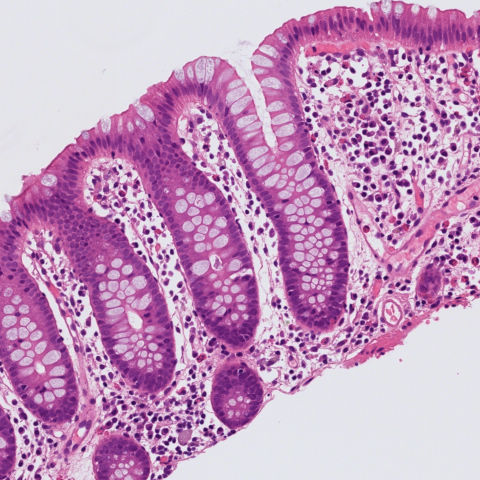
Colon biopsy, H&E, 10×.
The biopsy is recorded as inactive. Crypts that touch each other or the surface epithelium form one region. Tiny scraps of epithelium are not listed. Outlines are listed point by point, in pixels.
Epithelium:
479,11 432,13 389,0 368,11 335,6 288,21 254,52 261,61 251,63 273,146 251,91 234,67 215,56 188,62 136,105 84,131 0,215 0,359 24,406 59,426 72,419 80,400 55,315 23,262 31,241 45,235 62,247 88,289 103,346 132,387 161,391 178,361 174,326 156,278 120,228 85,200 88,175 99,160 125,161 139,174 173,238 207,329 238,349 253,341 262,314 254,262 224,194 184,149 180,122 193,107 216,117 274,225 294,317 311,331 330,333 347,305 349,235 299,99 299,57 325,45 379,42 479,54
243,362 224,364 215,373 211,390 216,416 234,430 246,426 257,416 265,395 259,376
428,265 419,274 416,281 416,293 419,297 427,301 432,301 439,292 441,276 433,266
0,404 0,479 3,479 15,466 17,440 8,415
98,444 93,455 96,479 147,479 149,477 150,458 147,452 133,440 121,435 111,435
Epithelium makes up about 50% of the tissue, in 5 regions, 3 cut by the border.